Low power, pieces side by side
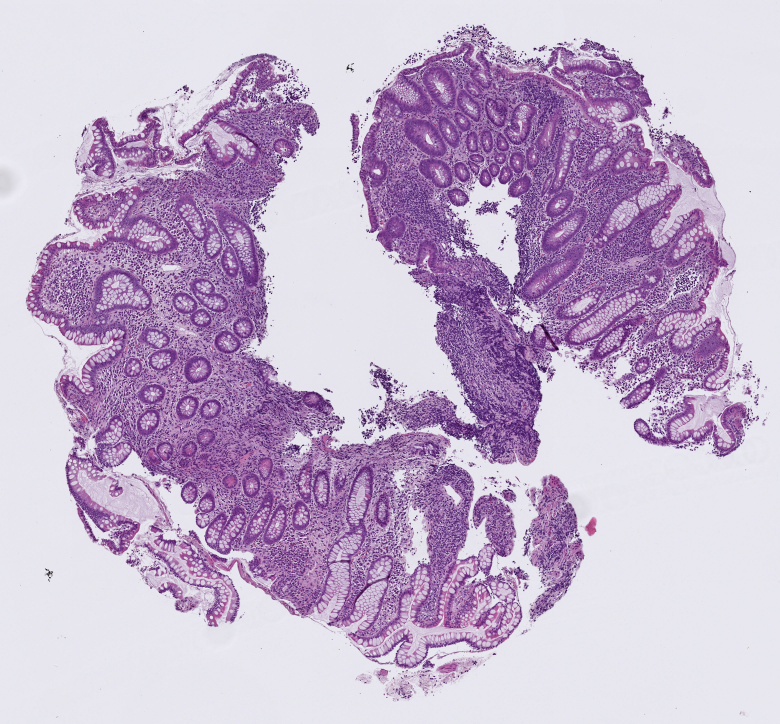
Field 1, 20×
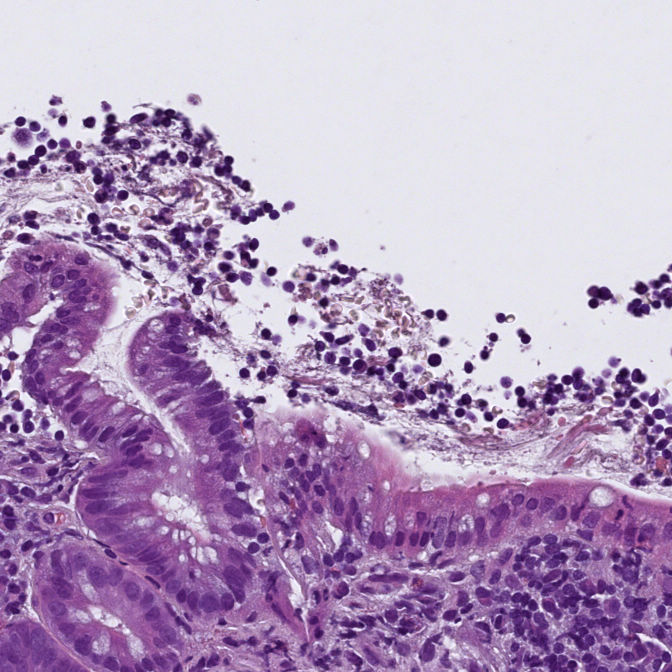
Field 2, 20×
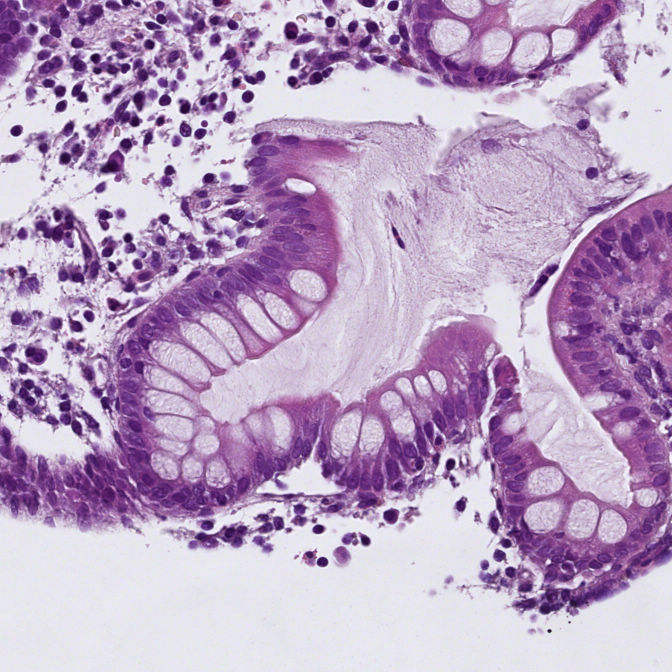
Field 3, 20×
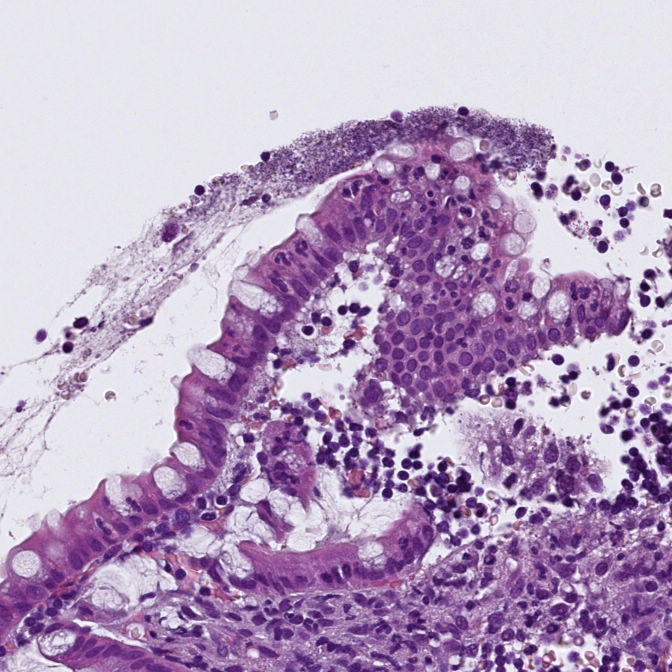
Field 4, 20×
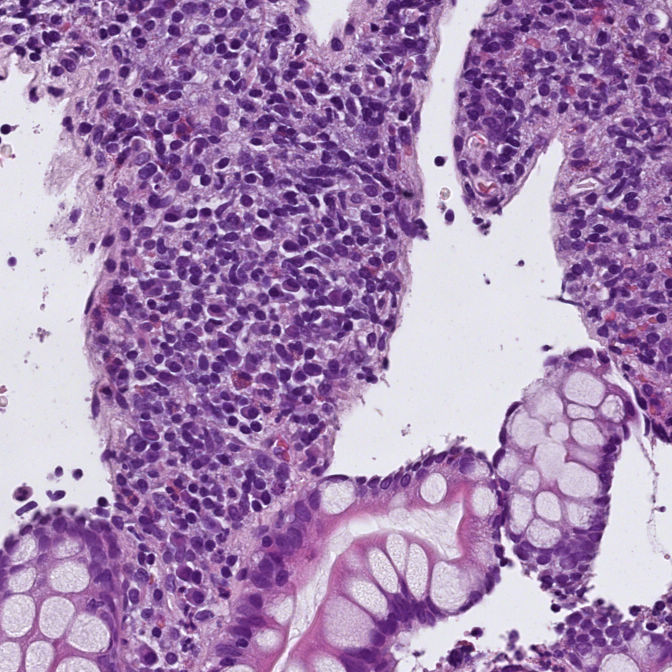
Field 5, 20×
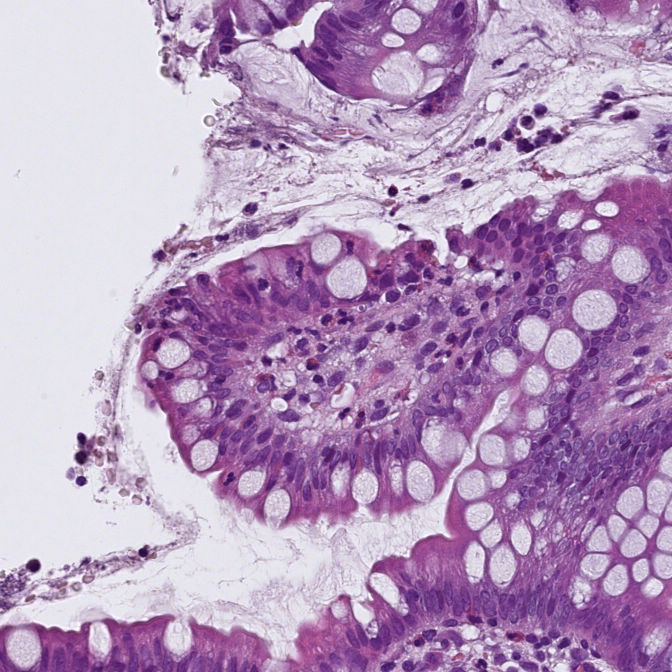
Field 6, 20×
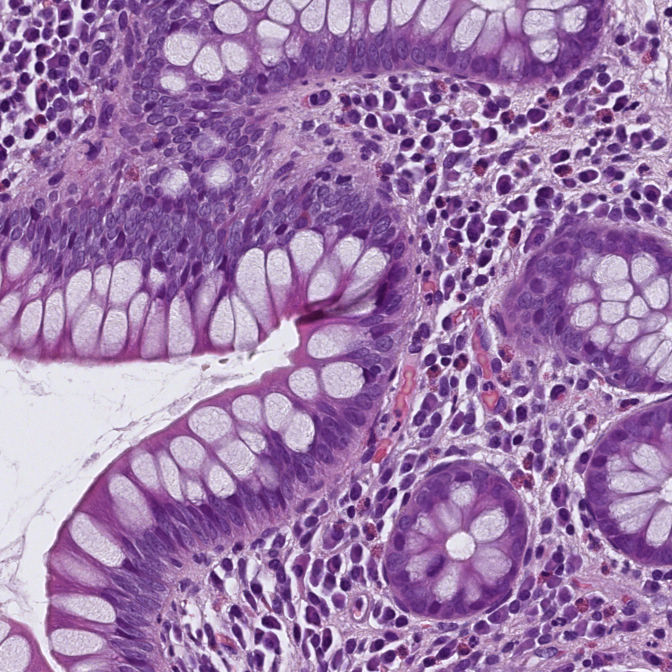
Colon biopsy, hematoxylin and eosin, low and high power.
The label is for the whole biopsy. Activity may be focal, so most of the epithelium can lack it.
Active colitis: neutrophils are present within the epithelium.